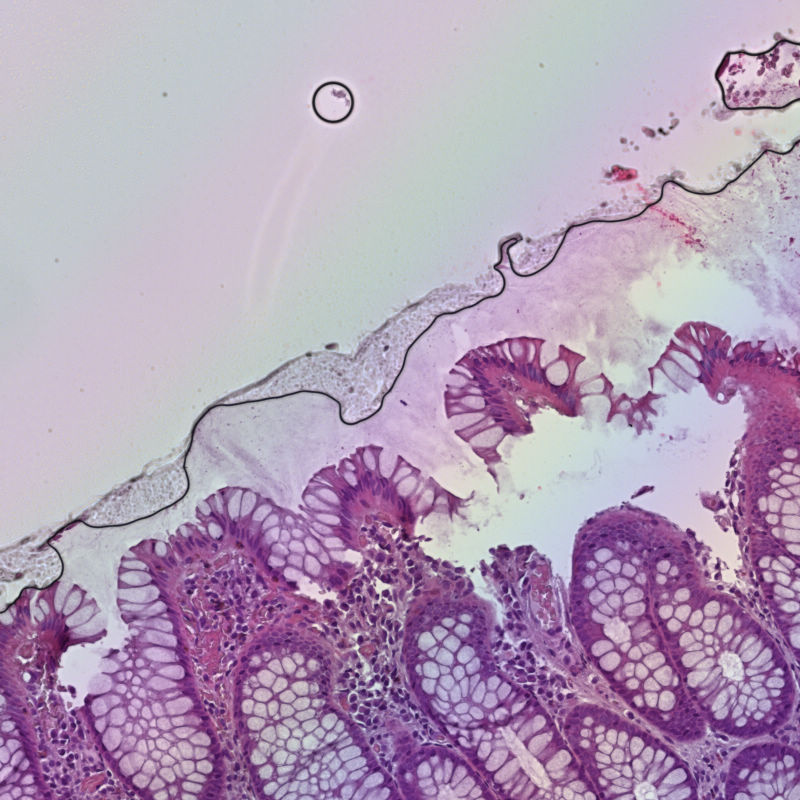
Colonic mucosa, H&E; the field is about 0.7 mm wide.
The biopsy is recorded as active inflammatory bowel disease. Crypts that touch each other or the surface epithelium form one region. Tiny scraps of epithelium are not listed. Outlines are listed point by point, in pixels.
Epithelium:
(456, 363) (443, 392) (444, 409) (456, 434) (487, 465) (501, 460) (507, 438) (530, 429) (519, 401) (542, 399) (577, 418) (586, 398) (603, 397) (608, 419) (623, 416) (640, 433) (652, 428) (648, 417) (656, 413) (652, 402) (658, 386) (684, 394) (703, 386) (722, 405) (741, 395) (750, 417) (743, 477) (751, 563) (774, 623) (799, 664) (799, 352) (769, 347) (762, 339) (736, 342) (708, 323) (689, 322) (647, 368) (650, 390) (639, 398) (616, 394) (603, 374) (580, 379) (584, 357) (565, 346) (546, 360) (545, 342) (537, 337) (480, 346)
(462, 500) (401, 456) (389, 464) (380, 447) (367, 445) (316, 473) (296, 511) (250, 487) (226, 487) (196, 508) (192, 522) (129, 547) (116, 597) (127, 641) (105, 658) (108, 688) (88, 695) (81, 709) (98, 754) (140, 799) (223, 799) (227, 765) (196, 680) (178, 582) (195, 565) (236, 551) (284, 592) (303, 580) (333, 591) (352, 578) (357, 565) (348, 554) (360, 551) (362, 525) (373, 515) (411, 529) (428, 517) (459, 516)
(59, 578) (43, 587) (24, 589) (0, 608) (0, 799) (57, 799) (40, 768) (35, 730) (19, 678) (18, 649) (49, 643) (60, 657) (70, 647) (92, 644) (106, 634) (104, 628) (83, 631) (99, 607) (83, 588) (66, 585)
(233, 674) (257, 799) (699, 799) (673, 748) (605, 708) (575, 707) (561, 734) (494, 660) (497, 619) (481, 595) (425, 594) (406, 618) (409, 687) (459, 751) (399, 734) (398, 786) (335, 703) (336, 660) (305, 612) (258, 634)
(588, 521) (575, 541) (567, 610) (587, 663) (618, 696) (686, 744) (709, 726) (751, 739) (783, 725) (797, 693) (786, 657) (758, 621) (707, 584) (688, 539) (656, 514)
(799, 751) (779, 743) (748, 746) (731, 762) (725, 799) (799, 799)
Epithelium makes up about 30% of the tissue, in 6 regions, 5 cut by the border.